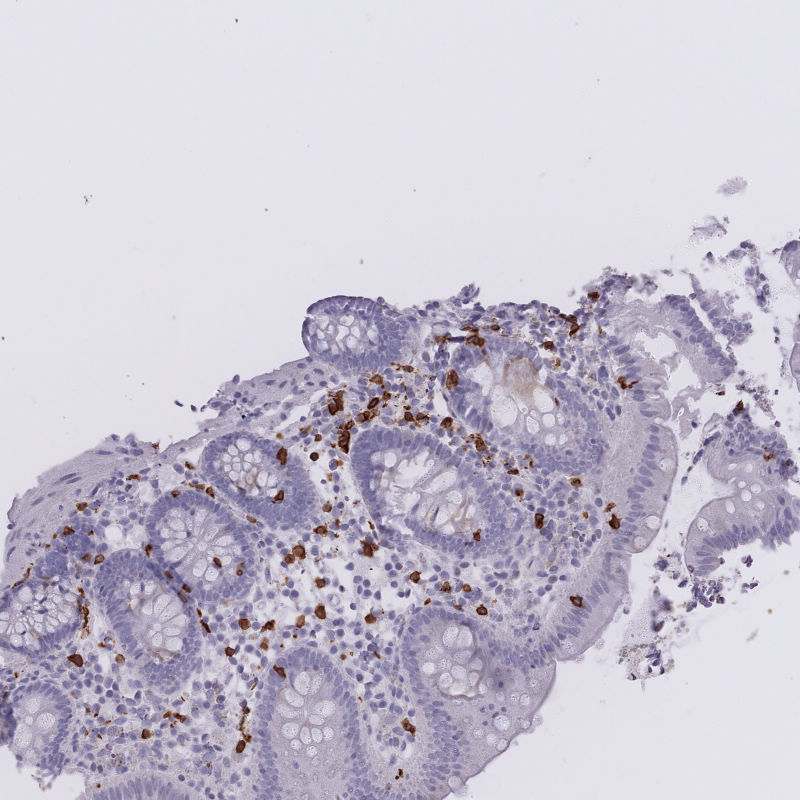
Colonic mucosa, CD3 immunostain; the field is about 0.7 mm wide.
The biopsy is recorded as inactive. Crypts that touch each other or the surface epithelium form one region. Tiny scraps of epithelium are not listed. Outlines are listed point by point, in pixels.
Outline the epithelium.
799,227 799,236 785,242 780,252 780,261 799,292
750,314 738,315 733,297 698,280 696,308 677,293 650,301 653,291 634,275 606,279 594,322 629,415 620,423 604,420 527,339 489,335 459,346 446,378 456,417 534,468 586,480 596,496 610,500 602,544 534,637 525,626 509,635 436,605 411,617 399,632 399,656 418,710 419,743 401,765 370,743 355,684 328,653 303,645 282,654 252,717 253,774 242,799 464,793 469,780 535,731 557,665 580,660 631,593 632,556 648,551 664,527 681,469 680,443 702,426 695,459 728,491 687,528 690,574 702,583 725,553 757,541 772,551 799,532 799,498 788,489 799,467 785,436 741,410 713,412 704,423 690,404 734,376 737,362 718,338 744,345 755,333; excluding 685,359 693,373 697,376 697,384 695,386 689,385 680,390 674,398 670,398 665,395 665,392 670,387 668,373 674,372 681,361; excluding 636,335 638,333 644,333 649,338 655,339 661,334 664,334 674,343 676,348 670,355 662,357 657,361 645,349 644,342 636,339
300,338 315,360 344,377 364,377 416,353 432,317 418,307 398,310 370,297 337,294 307,308
799,312 793,326 792,347 788,358 790,375 799,394
250,529 207,493 176,488 152,506 140,548 102,557 97,527 74,517 0,597 0,650 38,663 80,632 90,599 147,686 173,695 204,670 197,608 243,601 259,579
207,445 200,459 203,476 244,513 282,531 302,530 319,514 321,494 305,459 283,443 238,429
356,440 350,457 353,482 388,541 492,561 509,551 523,529 520,509 438,439 380,427
38,680 19,687 2,709 0,738 18,762 48,777 60,777 67,768 65,748 76,708 58,685
204,799 168,776 156,773 115,777 93,785 77,799
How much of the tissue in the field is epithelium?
About 55%.